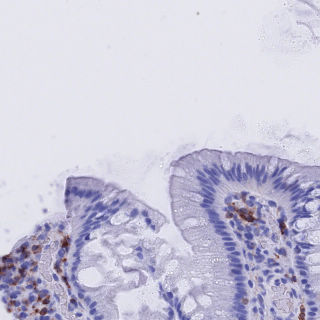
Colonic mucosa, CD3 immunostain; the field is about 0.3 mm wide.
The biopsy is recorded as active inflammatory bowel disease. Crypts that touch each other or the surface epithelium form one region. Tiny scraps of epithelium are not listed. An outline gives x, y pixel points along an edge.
Epithelium:
67,180 69,279 92,319 250,319 241,249 221,213 223,196 235,189 286,209 304,319 319,319 319,164 209,148 175,160 167,191 186,255 142,236 167,220 134,193 95,176; excluding 156,283 155,290 157,293 157,298 160,302 154,309 152,309 146,301 143,300 136,311 119,311 116,299 120,292 130,292 132,290 146,286 150,279
Epithelium makes up about 65% of the tissue, in 1 region, 1 cut by the border.